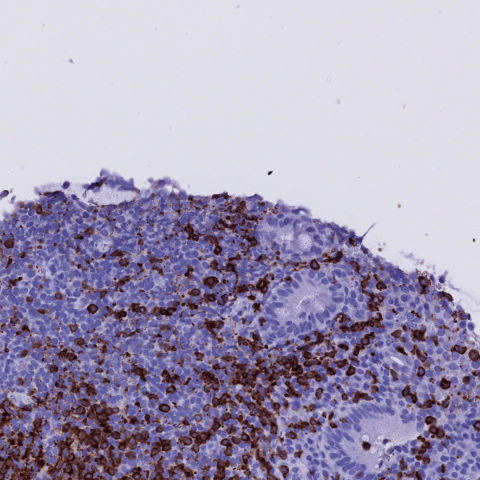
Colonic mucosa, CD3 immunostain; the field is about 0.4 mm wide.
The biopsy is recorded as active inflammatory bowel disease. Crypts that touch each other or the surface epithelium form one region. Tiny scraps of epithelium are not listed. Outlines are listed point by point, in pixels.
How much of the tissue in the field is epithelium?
About 10%.
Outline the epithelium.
(262, 231) (274, 253) (294, 260) (319, 258) (342, 240) (342, 233) (330, 222) (305, 216) (275, 218)
(331, 270) (310, 265) (286, 277) (264, 306) (260, 323) (265, 336) (284, 342) (310, 335) (325, 325) (345, 301) (344, 288)
(364, 401) (326, 427) (323, 448) (334, 468) (350, 479) (384, 479) (382, 446) (421, 433) (425, 421) (409, 408)